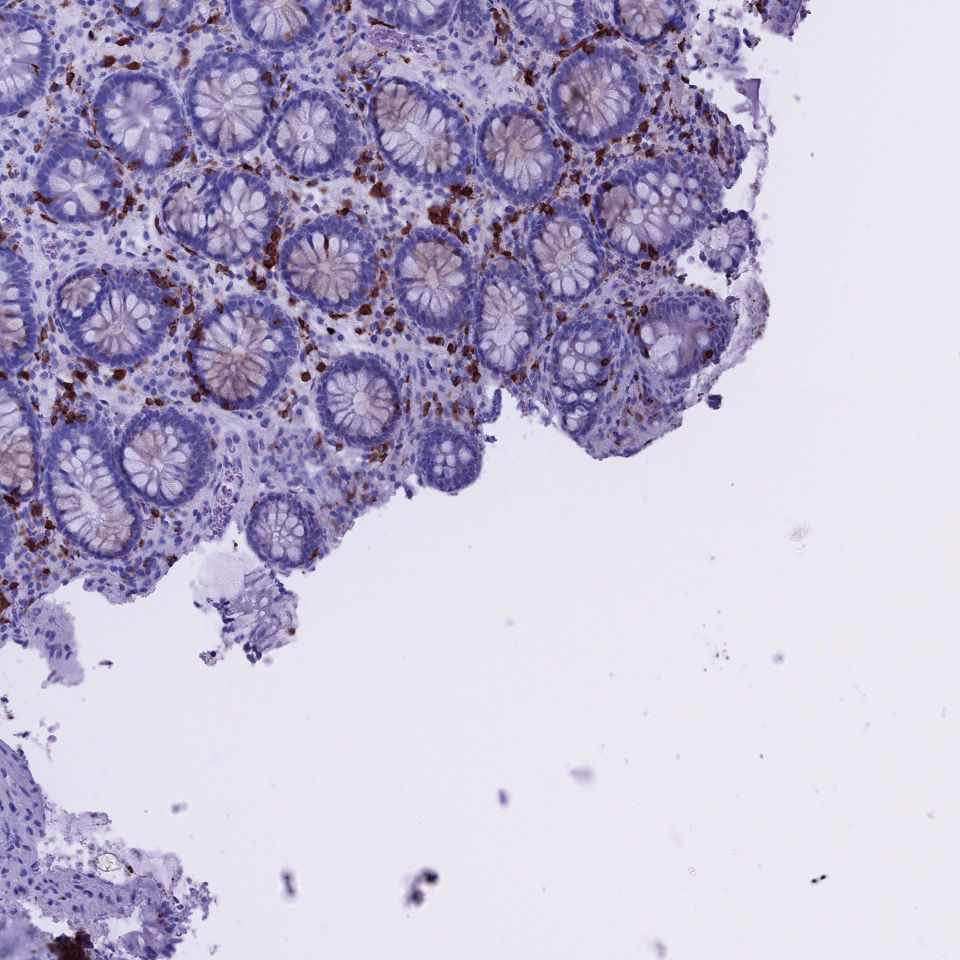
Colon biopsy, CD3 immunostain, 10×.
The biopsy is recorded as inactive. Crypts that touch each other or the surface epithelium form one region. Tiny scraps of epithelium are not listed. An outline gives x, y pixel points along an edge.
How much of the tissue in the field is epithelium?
About 45%.
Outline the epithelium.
(0, 0) (0, 116) (9, 116) (43, 95) (53, 51) (47, 32) (35, 17) (3, 11) (9, 0)
(107, 79) (94, 98) (92, 116) (110, 150) (132, 169) (150, 175) (179, 163) (187, 148) (186, 127) (169, 86) (143, 72) (121, 72)
(113, 0) (121, 12) (132, 21) (147, 29) (164, 33) (174, 30) (192, 13) (197, 1)
(196, 65) (185, 88) (187, 111) (197, 135) (216, 153) (244, 153) (268, 131) (275, 157) (293, 174) (312, 176) (342, 165) (355, 149) (357, 129) (327, 93) (303, 91) (274, 118) (277, 82) (264, 63) (246, 53) (221, 51)
(231, 0) (234, 20) (245, 38) (269, 50) (297, 50) (307, 44) (328, 10) (328, 0)
(356, 0) (362, 8) (384, 22) (419, 35) (432, 33) (444, 26) (453, 6) (453, 0)
(384, 78) (368, 94) (368, 124) (377, 148) (412, 182) (455, 185) (469, 168) (473, 143) (464, 116) (414, 80)
(461, 0) (460, 17) (465, 32) (471, 36) (484, 34) (488, 27) (488, 12) (482, 6) (481, 0)
(505, 103) (493, 108) (479, 127) (477, 146) (482, 168) (510, 201) (535, 203) (558, 183) (562, 159) (535, 112) (518, 103)
(501, 0) (519, 29) (549, 51) (576, 44) (590, 22) (589, 0)
(615, 47) (592, 46) (576, 53) (552, 80) (550, 103) (555, 121) (581, 144) (617, 140) (634, 127) (645, 87) (637, 67)
(611, 1) (612, 17) (621, 33) (642, 46) (654, 45) (676, 32) (686, 14) (684, 0)
(806, 0) (773, 0) (767, 18) (768, 29) (776, 35) (786, 36) (793, 30) (801, 11) (804, 9)
(0, 242) (0, 490) (23, 503) (43, 485) (69, 543) (98, 560) (119, 559) (142, 531) (133, 497) (169, 508) (192, 501) (215, 465) (211, 439) (171, 409) (135, 415) (117, 444) (93, 419) (74, 415) (51, 433) (42, 460) (35, 414) (8, 376) (37, 341) (31, 271) (16, 248)
(62, 142) (37, 170) (34, 184) (39, 201) (52, 217) (71, 225) (89, 225) (110, 216) (121, 185) (115, 166) (95, 151)
(173, 184) (160, 206) (162, 221) (176, 239) (208, 258) (240, 265) (271, 239) (279, 204) (255, 174) (206, 169)
(332, 215) (303, 225) (284, 244) (279, 271) (287, 287) (311, 304) (347, 311) (362, 303) (375, 285) (379, 259) (367, 231)
(417, 229) (400, 246) (392, 265) (398, 301) (410, 318) (440, 332) (455, 329) (472, 306) (472, 343) (479, 361) (494, 377) (514, 375) (538, 338) (537, 291) (513, 263) (491, 265) (476, 285) (471, 258) (454, 237) (435, 228)
(558, 203) (535, 221) (526, 251) (544, 293) (557, 302) (572, 304) (597, 286) (603, 257) (581, 211) (573, 204)
(597, 190) (592, 211) (610, 248) (631, 260) (662, 257) (709, 233) (703, 261) (715, 273) (731, 274) (755, 232) (745, 212) (723, 210) (724, 189) (713, 166) (686, 154) (635, 161)
(59, 285) (56, 312) (70, 340) (95, 362) (142, 363) (158, 351) (174, 325) (173, 299) (135, 268) (86, 266)
(235, 294) (197, 323) (186, 358) (202, 395) (226, 410) (249, 410) (278, 389) (295, 362) (298, 339) (278, 306)
(346, 355) (328, 368) (316, 387) (318, 416) (347, 444) (380, 448) (399, 426) (400, 388) (375, 356)
(597, 316) (566, 324) (551, 351) (550, 395) (560, 428) (577, 443) (597, 423) (610, 364) (609, 328)
(727, 301) (707, 292) (663, 300) (643, 311) (631, 338) (650, 380) (686, 380) (725, 349) (737, 323)
(0, 498) (0, 568) (6, 562) (12, 550) (15, 539) (15, 528) (12, 512) (6, 502)
(271, 492) (250, 507) (246, 541) (263, 561) (283, 569) (303, 567) (316, 556) (324, 542) (323, 525) (312, 508) (298, 497)
(442, 424) (429, 431) (420, 442) (417, 469) (424, 474) (431, 487) (445, 493) (454, 493) (466, 488) (477, 478) (482, 467) (482, 453) (471, 438) (452, 425)
(267, 568) (247, 575) (240, 593) (217, 605) (224, 636) (230, 642) (241, 642) (251, 657) (294, 636) (295, 596)
(153, 892) (141, 912) (140, 927) (124, 935) (120, 942) (128, 953) (141, 959) (168, 959) (180, 939) (179, 925) (169, 905)